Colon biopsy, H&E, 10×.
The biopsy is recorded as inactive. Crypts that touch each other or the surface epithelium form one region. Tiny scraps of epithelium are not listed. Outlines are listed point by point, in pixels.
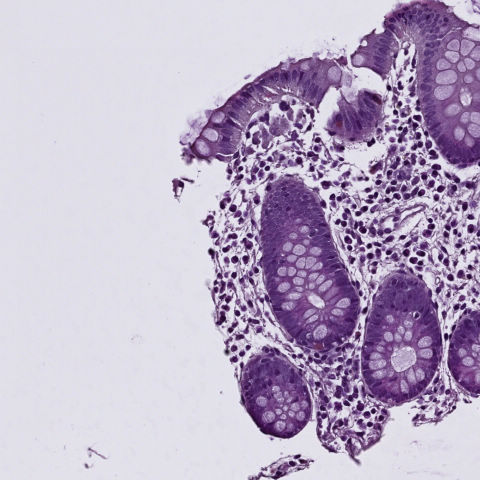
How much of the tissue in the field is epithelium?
About 45%.
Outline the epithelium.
(346, 61) (310, 57) (280, 64) (263, 73) (207, 114) (205, 124) (190, 146) (192, 155) (204, 162) (227, 161) (238, 147) (250, 119) (284, 96) (296, 96) (317, 109) (332, 88) (337, 90) (343, 86)
(381, 95) (375, 90) (363, 89) (341, 96) (337, 110) (328, 121) (331, 132) (349, 141) (358, 141) (371, 134) (383, 117)
(401, 5) (386, 17) (381, 31) (361, 40) (350, 63) (385, 79) (401, 48) (413, 45) (428, 132) (451, 164) (472, 165) (479, 161) (479, 39) (469, 35) (472, 25) (442, 2)
(281, 178) (267, 188) (261, 210) (265, 288) (287, 334) (302, 347) (325, 351) (353, 333) (361, 301) (320, 199) (302, 181)
(258, 355) (246, 366) (241, 380) (246, 409) (264, 433) (283, 440) (294, 437) (311, 420) (310, 392) (289, 361)
(404, 274) (390, 276) (382, 285) (362, 347) (365, 383) (377, 399) (394, 406) (425, 391) (443, 355) (433, 301) (424, 284)
(475, 312) (458, 326) (448, 352) (448, 367) (459, 387) (479, 395) (479, 312)